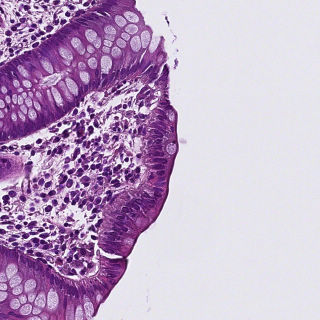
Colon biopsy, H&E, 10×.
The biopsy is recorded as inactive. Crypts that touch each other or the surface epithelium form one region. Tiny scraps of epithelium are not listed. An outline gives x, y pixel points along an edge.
Epithelium:
(136, 0) (96, 0) (38, 47) (0, 68) (0, 144) (46, 128) (90, 93) (139, 81) (158, 93) (143, 132) (144, 177) (106, 212) (96, 272) (80, 280) (65, 278) (0, 243) (0, 319) (93, 318) (123, 277) (140, 235) (165, 205) (180, 148) (179, 116) (170, 100) (164, 45) (155, 41)
(0, 155) (0, 183) (16, 178) (23, 171) (23, 165) (18, 160)
Epithelium makes up about 55% of the tissue, in 2 regions, 2 cut by the border.